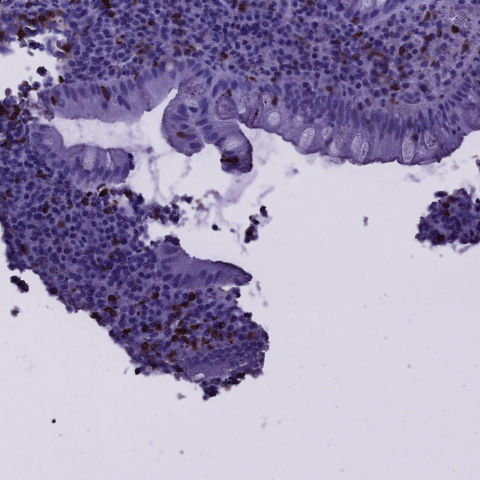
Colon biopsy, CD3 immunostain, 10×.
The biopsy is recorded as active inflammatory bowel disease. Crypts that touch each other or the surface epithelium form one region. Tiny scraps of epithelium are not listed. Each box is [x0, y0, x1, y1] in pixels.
Epithelium:
[31, 52, 479, 187]
[323, 0, 422, 24]
[159, 242, 252, 289]
[177, 339, 267, 379]
Epithelium makes up about 30% of the tissue, in 4 regions, 2 cut by the border.